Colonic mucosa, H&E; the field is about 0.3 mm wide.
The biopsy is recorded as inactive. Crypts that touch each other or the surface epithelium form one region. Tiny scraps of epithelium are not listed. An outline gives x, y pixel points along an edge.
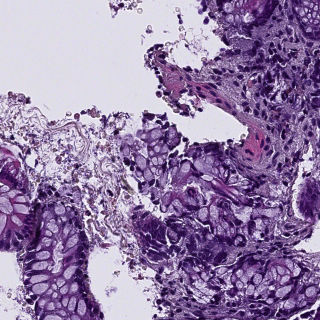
Epithelium:
(124, 142) (137, 185) (168, 217) (139, 211) (133, 218) (138, 244) (153, 261) (177, 259) (179, 275) (205, 307) (196, 317) (153, 319) (289, 319) (319, 301) (319, 276) (298, 254) (249, 254) (225, 265) (233, 251) (265, 240) (276, 215) (219, 145) (195, 145) (180, 154) (180, 136) (158, 121)
(218, 21) (237, 36) (250, 36) (269, 23) (280, 0) (218, 0)
(290, 0) (290, 17) (301, 34) (311, 41) (319, 42) (319, 0)
(0, 143) (0, 252) (24, 254) (35, 316) (102, 319) (89, 285) (90, 245) (77, 191) (48, 183) (34, 195) (20, 161)
(311, 176) (305, 180) (299, 193) (296, 211) (302, 218) (319, 222) (319, 176)
Epithelium makes up about 45% of the tissue, in 5 regions, 5 cut by the border.